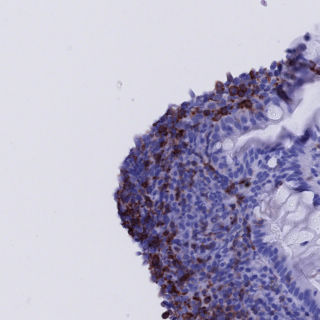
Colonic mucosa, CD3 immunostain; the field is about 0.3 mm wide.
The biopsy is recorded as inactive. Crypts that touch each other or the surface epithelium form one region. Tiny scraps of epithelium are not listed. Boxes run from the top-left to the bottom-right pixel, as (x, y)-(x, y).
Epithelium:
(203, 44)-(319, 319)
Epithelium makes up about 35% of the tissue, in 1 region, 1 cut by the border.